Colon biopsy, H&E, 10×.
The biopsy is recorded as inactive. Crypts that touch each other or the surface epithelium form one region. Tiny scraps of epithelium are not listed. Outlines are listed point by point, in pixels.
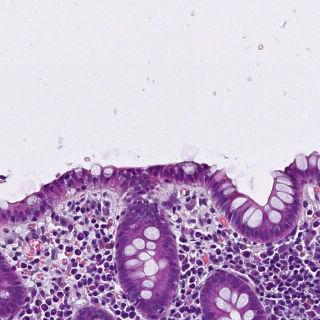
Epithelium:
0,250 0,318 7,319 16,315 21,309 27,290 20,276
319,153 295,160 277,176 263,205 239,191 224,170 190,158 149,167 100,165 97,172 78,167 20,200 0,204 0,229 46,218 79,193 112,190 124,208 116,236 119,281 137,309 151,317 170,305 181,273 170,223 156,199 163,186 204,188 223,217 241,234 258,242 271,242 296,225 304,188 319,186
205,282 201,291 204,319 267,319 256,294 238,275 218,271
Epithelium makes up about 45% of the tissue, in 3 regions, 3 cut by the border.